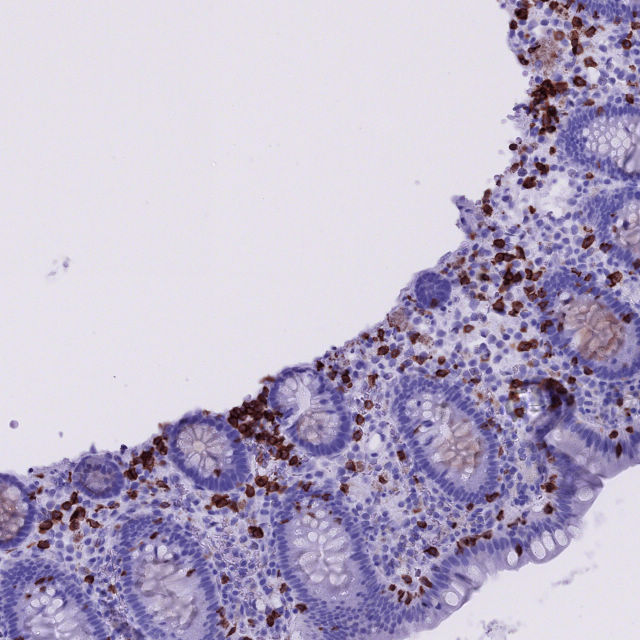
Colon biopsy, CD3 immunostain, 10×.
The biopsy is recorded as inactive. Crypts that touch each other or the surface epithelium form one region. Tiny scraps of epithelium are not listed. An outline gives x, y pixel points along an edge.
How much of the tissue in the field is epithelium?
About 45%.
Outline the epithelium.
(639, 103) (606, 103) (569, 118) (557, 138) (569, 162) (613, 178) (639, 181)
(563, 0) (573, 9) (608, 23) (629, 24) (639, 20) (639, 0)
(580, 202) (574, 211) (575, 221) (595, 231) (609, 257) (639, 274) (639, 190) (597, 193)
(284, 369) (270, 386) (271, 416) (294, 444) (311, 455) (330, 457) (340, 452) (352, 434) (342, 391) (316, 367)
(400, 378) (390, 411) (419, 469) (456, 502) (490, 503) (501, 481) (501, 448) (491, 421) (452, 383) (416, 374)
(425, 270) (413, 282) (413, 294) (418, 307) (424, 310) (436, 310) (449, 302) (452, 294) (452, 282) (434, 270)
(541, 284) (536, 297) (541, 332) (562, 354) (604, 380) (639, 373) (639, 315) (588, 274) (556, 272)
(0, 473) (0, 550) (8, 550) (31, 534) (36, 503) (28, 486) (13, 475)
(87, 457) (73, 470) (73, 480) (79, 491) (94, 499) (106, 499) (120, 493) (124, 487) (124, 474) (108, 456)
(170, 427) (169, 457) (199, 488) (228, 493) (247, 481) (251, 472) (250, 453) (230, 423) (218, 415) (199, 411)
(639, 422) (620, 431) (547, 412) (535, 429) (556, 474) (545, 506) (500, 534) (463, 541) (413, 593) (382, 578) (361, 526) (332, 488) (288, 489) (273, 532) (278, 569) (296, 600) (287, 639) (407, 639) (437, 627) (499, 572) (554, 559) (583, 528) (604, 481) (639, 465)
(0, 570) (0, 606) (11, 639) (112, 639) (75, 575) (59, 564) (29, 556) (10, 559)
(116, 527) (123, 595) (151, 639) (242, 639) (220, 605) (207, 553) (162, 514) (144, 514)